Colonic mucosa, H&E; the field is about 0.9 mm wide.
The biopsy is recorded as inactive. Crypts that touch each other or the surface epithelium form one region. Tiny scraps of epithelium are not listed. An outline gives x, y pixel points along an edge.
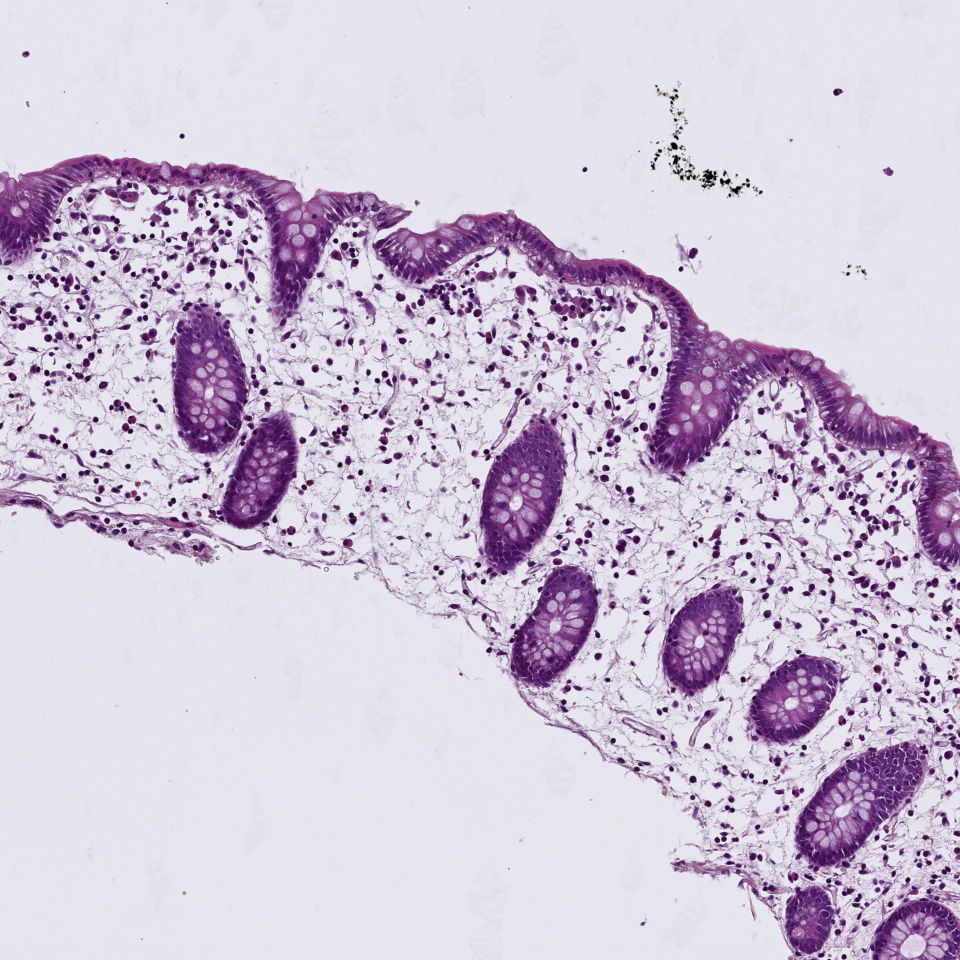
Epithelium:
(0, 174) (0, 253) (10, 266) (32, 259) (50, 234) (64, 199) (74, 189) (97, 180) (113, 178) (162, 188) (198, 189) (201, 197) (218, 189) (249, 195) (261, 206) (270, 230) (268, 310) (279, 329) (299, 312) (324, 246) (342, 224) (352, 219) (369, 222) (378, 233) (390, 230) (373, 247) (387, 271) (406, 284) (417, 285) (442, 274) (471, 253) (501, 248) (523, 255) (529, 268) (540, 276) (588, 288) (627, 289) (637, 297) (644, 294) (650, 298) (652, 317) (670, 335) (669, 375) (654, 430) (646, 441) (649, 460) (657, 472) (675, 474) (702, 462) (741, 404) (762, 383) (794, 377) (809, 390) (833, 435) (859, 450) (900, 453) (917, 462) (919, 539) (933, 562) (946, 570) (959, 568) (959, 473) (946, 443) (901, 419) (878, 414) (809, 351) (730, 339) (711, 330) (682, 293) (665, 280) (620, 259) (579, 258) (513, 213) (465, 214) (434, 231) (418, 233) (399, 225) (406, 217) (400, 208) (371, 192) (324, 191) (305, 200) (289, 181) (232, 164) (181, 166) (92, 154) (18, 178)
(199, 308) (179, 329) (173, 396) (183, 442) (200, 455) (213, 456) (225, 450) (239, 431) (248, 398) (247, 376) (228, 331)
(283, 413) (258, 428) (230, 478) (222, 512) (236, 528) (247, 530) (266, 521) (294, 478) (299, 451) (292, 423)
(546, 422) (532, 424) (502, 453) (483, 491) (484, 550) (504, 573) (543, 539) (561, 498) (568, 457) (563, 439)
(573, 566) (556, 569) (548, 577) (536, 608) (514, 638) (513, 667) (523, 682) (535, 687) (559, 678) (573, 663) (597, 617) (598, 591) (590, 577)
(729, 588) (709, 589) (691, 599) (666, 632) (664, 671) (686, 693) (716, 681) (733, 653) (743, 612)
(829, 661) (797, 658) (782, 665) (760, 688) (749, 715) (763, 738) (784, 744) (799, 740) (818, 725) (838, 689) (837, 670)
(925, 748) (909, 741) (872, 748) (828, 777) (796, 825) (803, 856) (824, 868) (853, 856) (921, 785) (930, 758)
(816, 886) (800, 890) (788, 902) (785, 931) (790, 943) (806, 954) (819, 950) (826, 943) (835, 920) (830, 898)
(959, 920) (948, 908) (928, 899) (905, 904) (880, 927) (872, 959) (957, 959)
Epithelium makes up about 30% of the tissue, in 10 regions, 2 cut by the border.